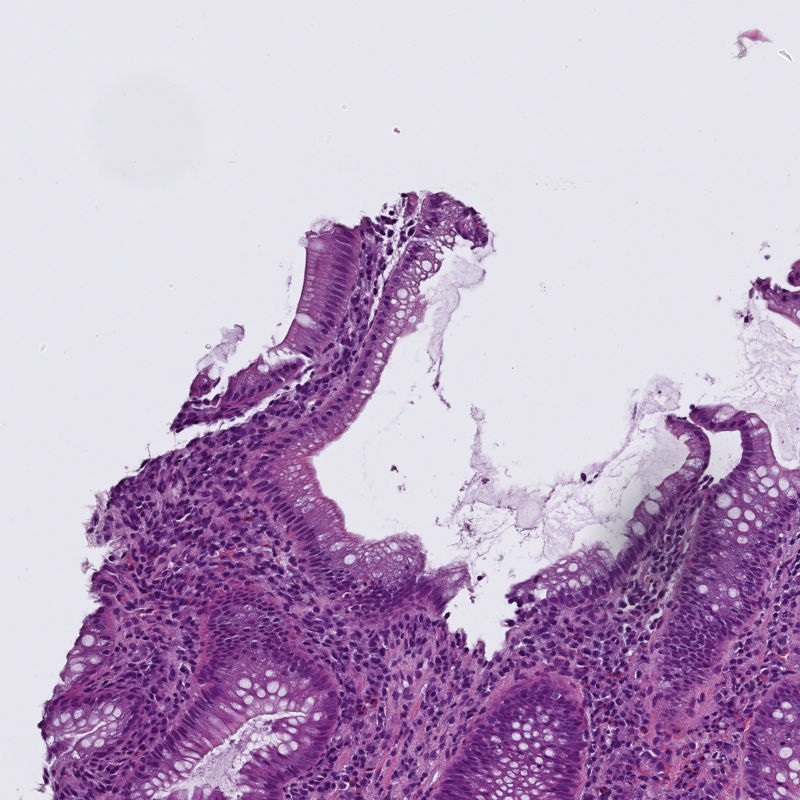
Colon biopsy, H&E, 10×.
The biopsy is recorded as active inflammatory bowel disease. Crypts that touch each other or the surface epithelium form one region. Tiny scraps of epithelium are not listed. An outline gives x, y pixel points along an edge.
Epithelium makes up about 45% of the tissue, in 9 regions, 5 cut by the border.
Epithelium:
(361, 226) (335, 223) (325, 231) (306, 233) (303, 289) (286, 336) (231, 375) (220, 393) (201, 402) (204, 406) (256, 406) (323, 352) (337, 332) (353, 289) (364, 235)
(441, 192) (424, 202) (414, 237) (384, 285) (371, 333) (347, 381) (311, 416) (277, 434) (248, 473) (252, 494) (292, 541) (310, 579) (328, 597) (373, 616) (416, 606) (439, 616) (470, 580) (463, 564) (429, 568) (412, 537) (371, 541) (350, 532) (338, 505) (323, 493) (313, 463) (364, 410) (398, 339) (423, 321) (428, 306) (420, 285) (441, 266) (442, 248) (457, 237) (476, 247) (488, 242) (477, 212)
(220, 379) (218, 377) (214, 377) (211, 371) (207, 370) (195, 379) (191, 385) (190, 393) (192, 395) (206, 394) (220, 383)
(799, 260) (791, 267) (787, 277) (788, 283) (795, 288) (794, 291) (778, 286) (773, 287) (768, 279) (759, 278) (753, 285) (771, 311) (789, 319) (799, 327)
(729, 403) (694, 405) (687, 418) (667, 418) (667, 428) (687, 448) (685, 461) (641, 500) (623, 527) (617, 551) (602, 542) (580, 548) (513, 584) (507, 593) (516, 603) (554, 611) (616, 595) (678, 501) (705, 474) (712, 449) (700, 427) (737, 431) (740, 462) (705, 495) (651, 646) (652, 714) (657, 730) (671, 738) (683, 732) (719, 674) (729, 645) (759, 613) (781, 536) (799, 509) (799, 465) (783, 466) (767, 424)
(103, 568) (90, 582) (97, 607) (85, 619) (60, 674) (61, 682) (46, 704) (40, 723) (49, 767) (54, 773) (62, 769) (80, 769) (113, 756) (143, 718) (143, 698) (138, 693) (117, 688) (95, 693) (83, 690) (83, 686) (110, 666) (116, 657) (117, 581)
(274, 596) (245, 580) (199, 609) (203, 654) (192, 695) (172, 730) (117, 782) (116, 799) (284, 799) (284, 787) (320, 758) (338, 690); excluding (263, 719) (262, 730) (269, 741) (255, 749) (241, 768) (235, 785) (236, 797) (229, 796) (220, 787) (208, 783) (197, 784) (191, 788) (186, 786) (195, 778) (195, 769) (209, 753) (246, 724)
(578, 694) (549, 675) (501, 690) (431, 799) (579, 799) (587, 718)
(799, 658) (798, 671) (768, 693) (745, 736) (743, 799) (799, 799)